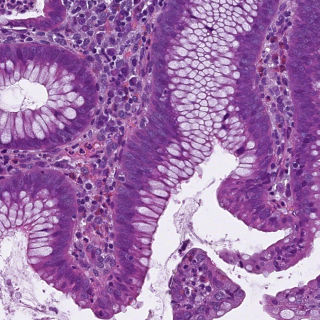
Colonic mucosa, H&E; the field is about 0.3 mm wide.
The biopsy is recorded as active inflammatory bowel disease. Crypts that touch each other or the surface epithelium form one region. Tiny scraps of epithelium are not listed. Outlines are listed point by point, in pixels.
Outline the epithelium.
(80, 57) (48, 43) (0, 45) (0, 92) (25, 79) (47, 93) (46, 102) (36, 108) (0, 107) (0, 150) (49, 151) (87, 129) (99, 91)
(319, 0) (297, 2) (286, 62) (295, 120) (290, 214) (269, 201) (272, 126) (255, 88) (280, 0) (170, 0) (154, 31) (149, 107) (120, 156) (115, 270) (92, 282) (74, 264) (77, 193) (51, 169) (0, 179) (0, 243) (20, 232) (26, 259) (43, 281) (79, 308) (111, 319) (137, 300) (161, 216) (218, 144) (238, 163) (217, 191) (220, 205) (253, 229) (285, 232) (238, 264) (264, 276) (307, 257) (319, 236)
(63, 0) (43, 0) (41, 13) (29, 19) (19, 20) (16, 23) (17, 26) (40, 33) (57, 28) (63, 22) (67, 12)
(194, 249) (182, 259) (169, 284) (173, 319) (220, 318) (243, 302) (245, 292) (207, 253)
(319, 276) (305, 286) (270, 296) (265, 306) (268, 314) (275, 319) (319, 319)
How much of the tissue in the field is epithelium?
About 65%.